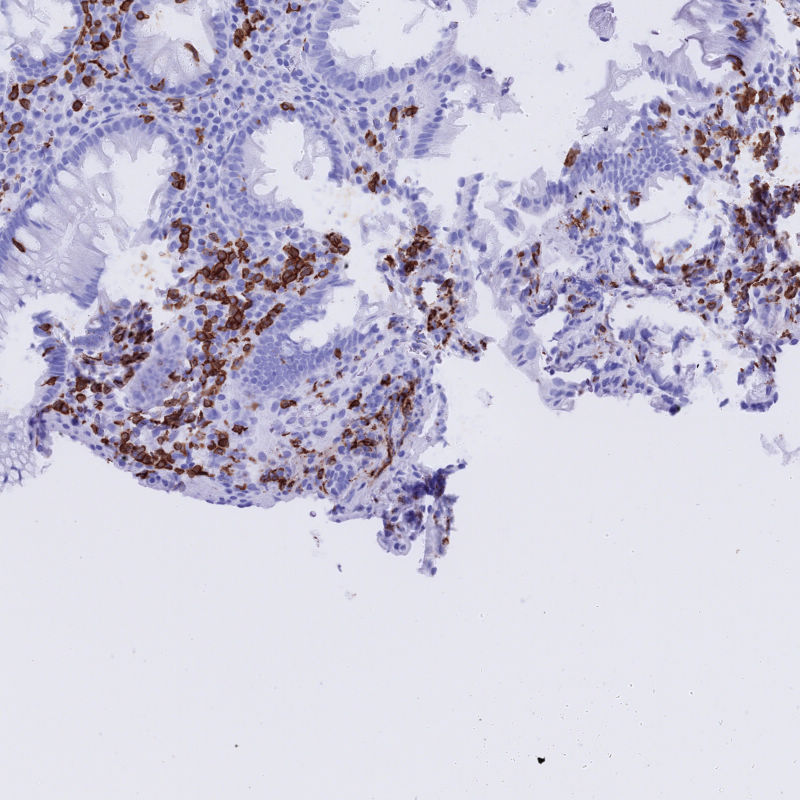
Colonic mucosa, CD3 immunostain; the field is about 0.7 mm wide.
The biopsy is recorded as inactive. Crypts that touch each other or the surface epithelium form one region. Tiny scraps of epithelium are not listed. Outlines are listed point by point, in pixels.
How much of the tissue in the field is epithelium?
About 40%.
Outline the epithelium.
(150, 115) (125, 115) (86, 134) (27, 193) (0, 233) (0, 353) (7, 316) (26, 306) (25, 296) (66, 294) (82, 311) (96, 304) (82, 335) (72, 335) (50, 309) (31, 317) (39, 338) (35, 350) (46, 368) (20, 414) (0, 411) (0, 491) (21, 485) (37, 469) (37, 453) (51, 457) (52, 434) (58, 431) (54, 406) (69, 376) (70, 352) (100, 349) (132, 307) (127, 297) (113, 300) (101, 279) (109, 255) (94, 239) (103, 241) (101, 230) (107, 227) (121, 249) (172, 236) (171, 213) (188, 186) (189, 160) (175, 132); excluding (162, 138) (165, 147) (161, 155) (171, 164) (158, 172) (164, 179) (150, 200) (148, 217) (139, 228) (135, 228) (116, 213) (114, 178) (109, 170) (113, 159) (104, 148) (112, 146) (114, 152) (120, 155) (126, 151) (131, 160) (135, 161) (139, 150) (144, 149) (149, 153) (155, 140)
(0, 0) (0, 13) (6, 23) (5, 28) (0, 31) (0, 38) (7, 36) (12, 40) (6, 50) (9, 52) (10, 64) (17, 73) (29, 78) (41, 78) (68, 62) (85, 23) (82, 0) (52, 0) (61, 5) (68, 3) (71, 6) (69, 15) (75, 21) (72, 25) (65, 25) (50, 44) (41, 42) (43, 35) (39, 29) (28, 36) (19, 36) (12, 25) (12, 6) (17, 6) (29, 18) (37, 18) (40, 10) (34, 8) (34, 0)
(136, 0) (121, 37) (123, 59) (138, 81) (174, 98) (194, 97) (214, 85) (231, 50) (226, 6) (249, 0); excluding (159, 4) (180, 8) (187, 14) (193, 5) (197, 5) (201, 9) (201, 24) (213, 53) (213, 59) (211, 61) (191, 42) (186, 41) (182, 45) (189, 58) (189, 62) (186, 64) (181, 59) (176, 48) (176, 43) (173, 40) (166, 40) (160, 34) (149, 34) (143, 29) (143, 26) (148, 23)
(317, 108) (291, 102) (274, 104) (254, 115) (233, 137) (221, 171) (221, 193) (227, 207) (237, 217) (272, 227) (303, 221) (303, 210) (290, 198) (277, 200) (276, 188) (265, 194) (254, 190) (258, 184) (266, 185) (264, 175) (272, 171) (260, 159) (265, 152) (263, 141) (256, 141) (253, 135) (266, 134) (276, 119) (285, 122) (297, 120) (303, 127) (304, 154) (293, 170) (303, 180) (309, 180) (315, 159) (326, 156) (330, 163) (326, 180) (342, 186) (346, 179) (344, 144) (334, 121)
(324, 0) (308, 40) (307, 55) (314, 72) (332, 90) (355, 98) (386, 95) (408, 87) (417, 89) (424, 102) (409, 156) (415, 160) (446, 157) (447, 146) (462, 128) (455, 121) (464, 109) (480, 111) (492, 100) (492, 76) (477, 59) (456, 49) (457, 33) (450, 26) (441, 31) (441, 38) (426, 55) (401, 67) (376, 69) (373, 54) (351, 57) (329, 41) (333, 30) (357, 25) (358, 20) (351, 16) (360, 10) (348, 0)
(703, 182) (696, 162) (682, 144) (672, 107) (665, 99) (658, 97) (638, 109) (612, 101) (607, 127) (592, 143) (569, 151) (556, 180) (547, 179) (546, 173) (539, 169) (524, 179) (515, 193) (514, 182) (500, 179) (494, 184) (497, 199) (485, 202) (484, 207) (502, 227) (518, 235) (524, 229) (520, 211) (540, 217) (557, 205) (572, 206) (585, 191) (592, 189) (610, 193) (634, 210) (648, 198) (650, 187) (662, 189) (657, 182) (659, 177) (672, 181) (678, 177) (690, 186) (686, 202) (700, 210) (698, 193)
(609, 1) (597, 4) (589, 13) (589, 25) (602, 42) (607, 42) (610, 39) (616, 17) (612, 15) (614, 9)
(747, 0) (688, 0) (674, 21) (685, 24) (692, 33) (668, 55) (647, 44) (635, 44) (641, 59) (637, 71) (663, 84) (675, 84) (697, 103) (722, 96) (731, 82) (750, 70) (766, 35) (766, 22); excluding (691, 40) (697, 42) (701, 51) (700, 61) (710, 70) (720, 69) (724, 63) (728, 63) (730, 65) (730, 69) (724, 74) (720, 81) (715, 83) (712, 81) (707, 81) (704, 77) (698, 77) (690, 58) (686, 54) (686, 50)
(391, 161) (385, 171) (390, 190) (397, 200) (406, 203) (407, 214) (414, 228) (423, 237) (431, 239) (443, 252) (450, 275) (448, 286) (458, 296) (454, 322) (456, 331) (479, 344) (488, 345) (496, 341) (492, 336) (467, 325) (467, 321) (478, 313) (474, 283) (480, 281) (490, 290) (497, 313) (510, 326) (501, 350) (511, 364) (531, 380) (540, 383) (544, 347) (533, 328) (541, 313) (535, 309) (535, 291) (517, 264) (516, 252) (510, 248) (500, 253) (503, 244) (498, 238) (498, 231) (488, 219) (480, 218) (474, 209) (484, 174) (476, 173) (459, 181) (460, 188) (455, 195) (457, 209) (453, 214) (454, 224) (441, 226) (440, 210) (429, 210) (427, 203) (420, 199) (421, 194) (430, 197) (432, 193) (409, 176) (399, 184) (396, 180) (398, 163)
(633, 225) (631, 231) (634, 238) (634, 249) (644, 258) (648, 268) (660, 274) (673, 274) (685, 268) (679, 261) (691, 248) (691, 244) (688, 241) (680, 240) (672, 246) (667, 246) (661, 251) (657, 251) (656, 246) (658, 244) (656, 242) (646, 242) (644, 239) (645, 225) (640, 222) (636, 222)
(176, 331) (156, 344) (152, 358) (130, 385) (127, 400) (134, 408) (145, 411) (161, 406) (181, 382) (185, 349)
(392, 304) (382, 300) (371, 302) (369, 295) (361, 290) (357, 294) (358, 309) (352, 325) (335, 328) (319, 346) (306, 337) (293, 339) (291, 334) (306, 322) (318, 322) (326, 316) (335, 289) (351, 287) (355, 283) (339, 274) (322, 278) (285, 307) (235, 360) (230, 373) (235, 395) (244, 403) (265, 403) (299, 388) (309, 378) (361, 351) (371, 351) (381, 339) (380, 323) (388, 317)
(621, 329) (618, 334) (634, 349) (642, 373) (662, 392) (685, 399) (696, 384) (698, 368) (694, 362) (683, 365) (679, 360) (696, 339) (691, 329) (676, 331) (668, 324) (659, 326) (642, 318)
(755, 360) (736, 373) (738, 385) (744, 388) (747, 387) (749, 377) (754, 375) (758, 378) (757, 382) (751, 383) (752, 387) (747, 390) (740, 407) (746, 412) (764, 413) (776, 402) (775, 374) (766, 362)
(752, 306) (754, 316) (766, 330) (781, 329) (794, 319) (793, 312) (779, 302) (758, 302)